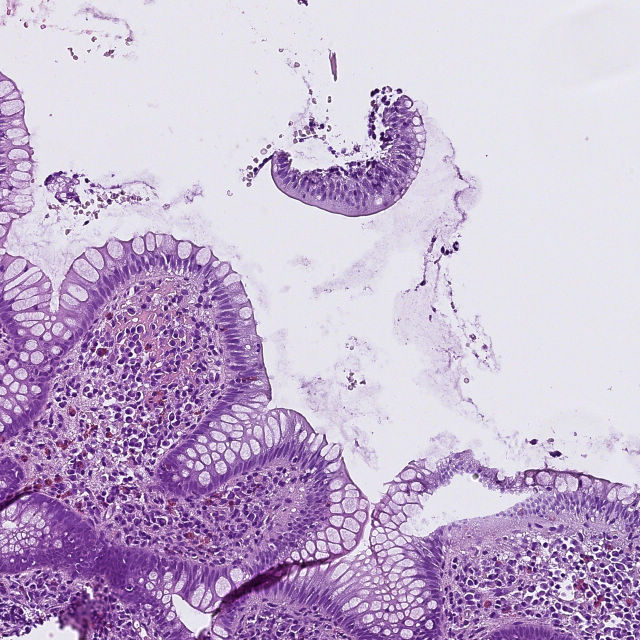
Colon biopsy, H&E, 10×.
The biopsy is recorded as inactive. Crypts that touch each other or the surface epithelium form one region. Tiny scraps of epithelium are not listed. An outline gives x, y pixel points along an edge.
Epithelium:
(0, 69) (0, 249) (4, 249) (13, 221) (30, 213) (35, 205) (32, 187) (35, 162) (25, 109) (5, 110) (6, 104) (21, 102) (22, 93)
(421, 116) (406, 96) (387, 110) (388, 151) (367, 171) (347, 178) (334, 178) (316, 170) (301, 171) (291, 166) (289, 154) (281, 152) (271, 160) (273, 181) (289, 197) (333, 214) (357, 218) (384, 211) (412, 179) (421, 147)
(0, 254) (0, 320) (10, 340) (9, 351) (0, 355) (0, 443) (41, 414) (57, 367) (107, 303) (147, 275) (183, 275) (210, 294) (226, 381) (215, 406) (158, 466) (158, 488) (173, 497) (197, 498) (250, 471) (284, 466) (298, 473) (303, 489) (252, 555) (213, 565) (108, 543) (58, 500) (21, 491) (21, 466) (3, 458) (2, 575) (53, 568) (75, 580) (104, 579) (163, 639) (234, 639) (253, 597) (313, 610) (354, 639) (442, 639) (441, 570) (452, 526) (424, 537) (406, 534) (402, 527) (423, 507) (420, 498) (449, 484) (455, 474) (479, 477) (488, 489) (503, 494) (530, 493) (497, 512) (497, 518) (518, 517) (537, 528) (585, 518) (639, 541) (639, 492) (622, 496) (619, 483) (547, 466) (501, 478) (469, 449) (454, 452) (434, 470) (425, 458) (411, 460) (372, 504) (352, 480) (342, 454) (332, 456) (328, 442) (319, 439) (303, 415) (286, 408) (266, 410) (272, 388) (245, 287) (231, 280) (235, 273) (228, 262) (212, 253) (202, 261) (203, 248) (190, 240) (164, 234) (159, 243) (148, 232) (140, 251) (133, 239) (122, 240) (120, 255) (106, 243) (96, 250) (103, 265) (95, 268) (95, 279) (75, 265) (69, 268) (55, 310) (52, 291) (44, 289) (48, 278) (33, 280) (25, 275) (30, 263) (13, 270) (19, 258) (7, 251); excluding (173, 596) (177, 595) (195, 610) (204, 614) (209, 614) (211, 616) (210, 625) (195, 636) (180, 619) (174, 609)
(482, 639) (578, 639) (548, 625) (537, 623) (502, 626)
Epithelium makes up about 45% of the tissue, in 4 regions, 3 cut by the border.